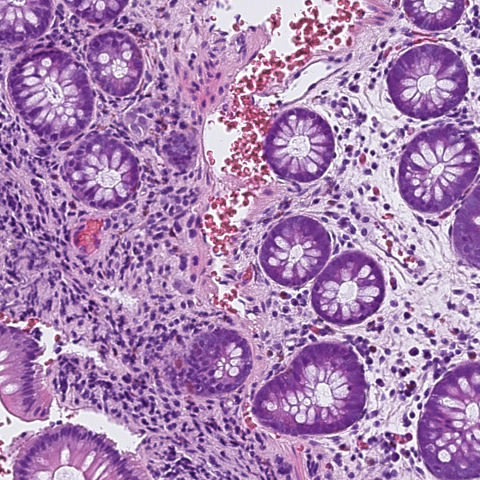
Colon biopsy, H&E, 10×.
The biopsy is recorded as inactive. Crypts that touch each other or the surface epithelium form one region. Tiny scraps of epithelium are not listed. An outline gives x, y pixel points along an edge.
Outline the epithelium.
(0, 0) (0, 46) (29, 42) (41, 36) (49, 27) (54, 9) (53, 0)
(48, 49) (28, 54) (11, 69) (8, 92) (29, 129) (54, 143) (88, 126) (95, 97) (82, 65) (64, 51)
(64, 1) (76, 15) (90, 23) (100, 25) (116, 19) (122, 13) (129, 0)
(107, 31) (90, 43) (87, 62) (103, 90) (122, 97) (137, 88) (145, 62) (139, 47) (127, 34)
(296, 107) (284, 112) (265, 134) (263, 157) (280, 178) (306, 184) (326, 172) (336, 154) (336, 139) (326, 119) (313, 110)
(443, 45) (411, 49) (392, 67) (388, 93) (403, 114) (423, 121) (446, 115) (464, 98) (469, 88) (468, 70)
(454, 125) (418, 134) (400, 159) (397, 177) (400, 194) (411, 208) (422, 213) (436, 214) (449, 208) (478, 173) (479, 148) (466, 131)
(403, 2) (405, 12) (417, 27) (429, 32) (439, 32) (454, 26) (460, 20) (466, 7) (466, 0) (444, 0) (439, 2) (441, 7) (435, 11) (427, 9) (425, 0) (404, 0)
(97, 136) (83, 142) (65, 163) (63, 177) (76, 198) (85, 205) (109, 211) (135, 196) (140, 184) (140, 164) (121, 142)
(192, 131) (174, 131) (166, 138) (162, 146) (167, 161) (182, 171) (195, 163) (200, 151) (197, 135)
(269, 233) (260, 252) (263, 269) (272, 280) (289, 288) (313, 280) (311, 303) (322, 319) (347, 327) (378, 311) (387, 284) (383, 270) (371, 257) (349, 251) (328, 262) (332, 249) (329, 235) (305, 215) (290, 215)
(479, 185) (458, 211) (454, 229) (449, 233) (449, 238) (460, 257) (470, 266) (478, 269)
(0, 323) (0, 400) (23, 421) (45, 421) (53, 397) (37, 360) (43, 350) (30, 331)
(248, 341) (239, 332) (227, 328) (201, 334) (166, 369) (171, 387) (202, 399) (235, 391) (247, 380) (254, 365)
(355, 353) (333, 341) (303, 349) (257, 394) (253, 412) (260, 423) (291, 437) (330, 435) (356, 423) (364, 411) (367, 382)
(479, 362) (449, 372) (418, 422) (419, 453) (438, 479) (479, 477)
(13, 462) (14, 479) (54, 479) (64, 466) (85, 479) (150, 479) (140, 462) (106, 435) (75, 424) (40, 434)
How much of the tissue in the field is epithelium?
About 30%.